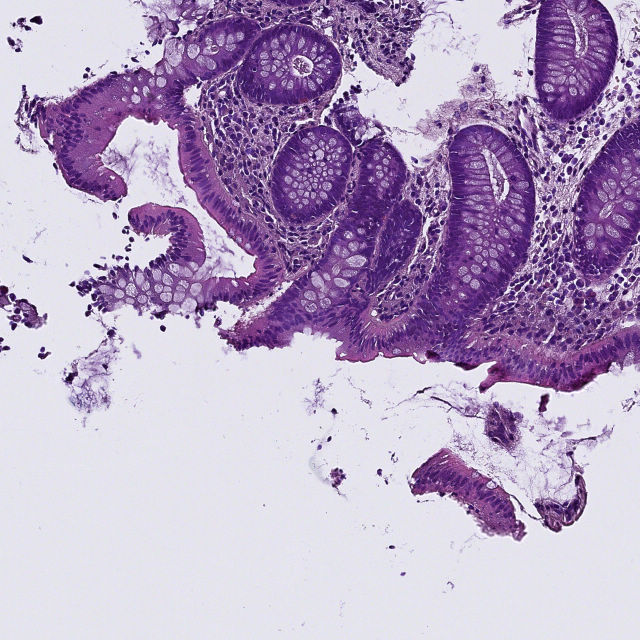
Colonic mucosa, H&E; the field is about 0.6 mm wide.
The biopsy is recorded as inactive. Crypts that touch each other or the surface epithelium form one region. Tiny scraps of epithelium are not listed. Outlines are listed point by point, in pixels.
Epithelium:
327,37 293,24 262,30 243,17 213,22 185,37 182,28 204,21 208,11 201,0 172,0 178,18 153,16 145,27 148,37 156,35 153,43 163,47 152,68 113,72 38,113 41,135 52,141 67,183 106,202 128,191 123,178 102,160 128,117 164,122 177,132 178,163 186,185 228,237 254,259 253,271 246,276 203,274 207,251 196,218 179,207 147,203 131,209 128,222 139,234 167,237 168,247 144,268 119,267 97,282 94,297 104,309 155,307 165,315 188,302 197,313 218,302 244,308 266,298 280,283 284,270 268,232 220,183 201,123 185,94 240,63 236,81 251,101 296,106 332,90 343,71 341,56
279,153 270,191 289,223 317,221 341,201 352,146 361,153 357,188 321,258 229,336 238,350 284,347 309,331 337,343 341,362 412,358 468,371 489,363 483,393 496,383 572,392 612,367 639,369 639,327 565,355 481,335 478,317 528,258 537,210 533,173 498,129 469,126 449,143 450,210 438,267 416,307 385,325 373,320 372,294 408,264 423,229 420,211 397,200 408,179 402,155 380,122 358,111 354,94 336,106 332,127 305,126
598,0 546,0 539,9 534,85 539,103 554,121 567,122 586,113 613,76 618,32
639,116 605,144 580,184 572,245 594,285 616,271 639,232
414,473 414,492 421,495 451,495 473,506 488,530 514,540 520,540 525,535 526,527 516,517 516,509 508,493 494,480 469,467 448,451 436,453
494,404 490,408 486,419 486,434 495,444 507,450 512,450 518,438 521,417 515,412
582,477 577,476 575,478 577,494 571,501 559,503 540,500 535,504 543,523 552,531 559,532 563,527 573,524 581,516 588,496
Epithelium makes up about 55% of the tissue, in 7 regions, 4 cut by the border.